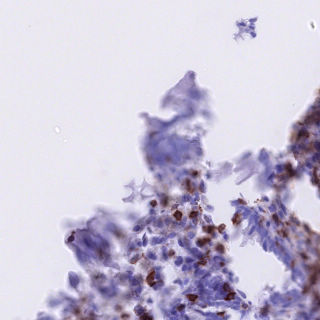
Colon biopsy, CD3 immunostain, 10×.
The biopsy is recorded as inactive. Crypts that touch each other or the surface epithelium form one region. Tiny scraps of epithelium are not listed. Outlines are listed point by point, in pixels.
Epithelium:
(189, 74) (162, 99) (162, 108) (175, 112) (169, 118) (154, 117) (148, 124) (143, 149) (145, 159) (153, 167) (172, 170) (195, 162) (203, 155) (199, 137) (191, 136) (189, 132) (191, 123) (204, 115) (207, 94)
(69, 230) (64, 237) (65, 243) (73, 251) (78, 263) (91, 272) (90, 283) (106, 301) (130, 303) (137, 300) (143, 291) (143, 284) (127, 269) (104, 274) (95, 270) (96, 267) (113, 265) (119, 257) (116, 246) (122, 245) (127, 239) (127, 230) (108, 216) (94, 217) (83, 227)
(275, 157) (267, 149) (259, 149) (256, 153) (248, 149) (231, 161) (225, 160) (216, 164) (215, 168) (210, 165) (205, 170) (205, 176) (210, 181) (220, 183) (235, 173) (237, 176) (234, 181) (237, 185) (252, 178) (253, 183) (258, 187) (266, 188) (274, 182) (276, 177)
(235, 200) (232, 203) (234, 211) (230, 219) (234, 238) (241, 237) (244, 243) (256, 242) (265, 252) (272, 253) (282, 263) (288, 274) (284, 283) (290, 286) (297, 285) (301, 273) (289, 248) (272, 233) (263, 216) (245, 201)
(164, 319) (230, 319) (232, 312) (245, 313) (249, 307) (229, 282) (198, 269)
Epithelium makes up about 35% of the tissue, in 5 regions, 1 cut by the border.